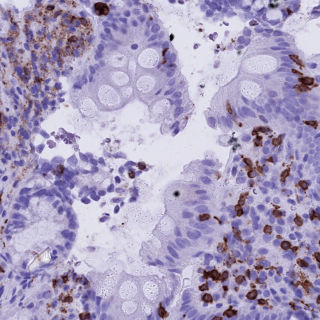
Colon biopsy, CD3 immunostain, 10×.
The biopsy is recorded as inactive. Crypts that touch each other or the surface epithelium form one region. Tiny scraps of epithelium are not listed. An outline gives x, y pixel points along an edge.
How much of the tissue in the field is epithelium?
About 50%.
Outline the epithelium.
69,0 97,19 92,57 69,82 71,107 97,118 138,102 154,118 160,134 174,137 185,130 195,103 173,37 154,4 146,0
197,0 207,20 237,17 245,23 234,46 236,73 210,100 203,115 207,126 225,136 255,123 284,132 315,181 319,203 319,89 290,31 302,0
107,162 87,153 52,160 39,169 40,182 19,190 4,229 12,282 0,319 43,319 47,301 39,284 69,259 80,223 74,201 103,198 119,184
318,319 300,307 216,311 200,302 186,270 215,241 219,186 233,174 212,150 167,188 162,219 138,251 141,271 92,269 80,281 97,319